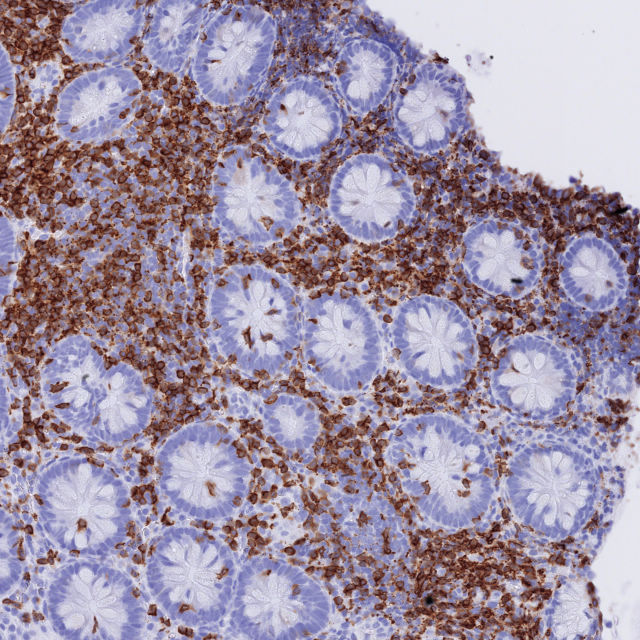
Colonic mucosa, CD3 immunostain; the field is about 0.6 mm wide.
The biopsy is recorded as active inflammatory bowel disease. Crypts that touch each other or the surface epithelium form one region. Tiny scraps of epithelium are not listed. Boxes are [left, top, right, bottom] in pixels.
Epithelium makes up about 40% of the tissue, in 23 regions, 8 cut by the border.
Epithelium:
[0, 43, 18, 137]
[56, 0, 276, 145]
[262, 79, 341, 160]
[335, 38, 396, 113]
[393, 61, 473, 154]
[0, 209, 21, 316]
[211, 148, 300, 245]
[329, 154, 416, 242]
[460, 220, 543, 299]
[559, 236, 633, 312]
[0, 364, 12, 438]
[42, 333, 156, 446]
[209, 264, 383, 393]
[392, 295, 478, 388]
[490, 335, 577, 422]
[0, 504, 27, 598]
[34, 456, 146, 639]
[155, 423, 253, 522]
[262, 393, 322, 457]
[387, 413, 495, 530]
[505, 442, 601, 540]
[145, 526, 332, 639]
[544, 565, 604, 639]